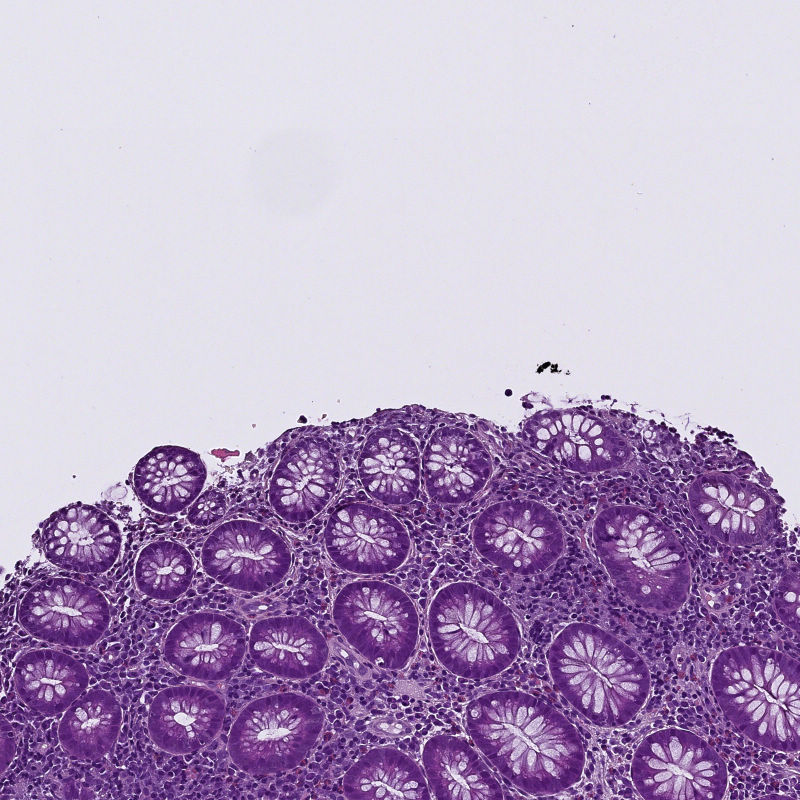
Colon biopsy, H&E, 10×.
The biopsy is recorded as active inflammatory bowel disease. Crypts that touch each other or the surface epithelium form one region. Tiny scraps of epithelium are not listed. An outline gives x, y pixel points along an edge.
Epithelium:
(55, 512) (43, 526) (41, 536) (51, 562) (84, 574) (104, 572) (115, 562) (121, 550) (121, 532) (102, 510) (76, 503)
(135, 465) (134, 490) (153, 510) (167, 514) (187, 510) (188, 523) (198, 527) (223, 517) (226, 497) (219, 490) (204, 489) (208, 473) (196, 453) (187, 448) (155, 448)
(316, 435) (295, 442) (285, 451) (270, 482) (271, 503) (282, 517) (294, 523) (319, 513) (336, 492) (341, 477) (341, 465) (332, 445)
(340, 504) (324, 532) (327, 551) (340, 567) (376, 575) (394, 570) (405, 560) (409, 538) (389, 512) (364, 502)
(358, 459) (366, 491) (393, 506) (405, 505) (416, 497) (422, 476) (433, 500) (446, 505) (467, 502) (483, 488) (492, 471) (483, 443) (457, 427) (437, 430) (422, 455) (406, 433) (395, 427) (381, 428) (367, 439)
(495, 504) (474, 526) (474, 543) (481, 554) (514, 574) (529, 576) (545, 570) (564, 546) (564, 535) (555, 516) (530, 500)
(524, 426) (523, 436) (534, 452) (561, 468) (607, 472) (631, 455) (626, 440) (609, 423) (581, 408) (537, 411)
(595, 523) (595, 548) (617, 588) (649, 609) (677, 609) (691, 581) (684, 545) (644, 509) (612, 506)
(691, 486) (689, 504) (702, 529) (719, 540) (735, 545) (767, 541) (779, 526) (777, 506) (752, 481) (728, 473) (711, 473)
(26, 594) (19, 620) (29, 632) (52, 643) (89, 646) (104, 634) (111, 619) (103, 595) (72, 578) (50, 577)
(159, 541) (140, 554) (135, 579) (142, 592) (167, 601) (180, 596) (191, 584) (194, 563) (189, 552) (180, 544)
(164, 647) (168, 662) (206, 682) (228, 677) (246, 651) (260, 668) (290, 679) (318, 672) (329, 654) (320, 632) (298, 616) (263, 619) (247, 640) (238, 623) (217, 612) (186, 617) (170, 633)
(218, 527) (202, 551) (203, 565) (211, 576) (234, 589) (259, 593) (287, 574) (290, 552) (273, 531) (248, 520)
(348, 585) (333, 609) (341, 632) (369, 660) (389, 669) (402, 667) (419, 636) (415, 607) (402, 591) (387, 583) (367, 580)
(453, 584) (439, 594) (429, 614) (429, 633) (437, 656) (448, 669) (466, 678) (479, 680) (495, 675) (512, 662) (520, 649) (517, 622) (509, 608) (485, 589) (472, 583)
(575, 623) (551, 648) (549, 665) (556, 686) (593, 723) (606, 728) (622, 725) (636, 715) (648, 695) (650, 676) (644, 661) (608, 631)
(799, 558) (781, 576) (774, 596) (774, 606) (780, 618) (787, 626) (799, 631)
(1, 714) (0, 714) (0, 774) (11, 762) (16, 751) (16, 736) (14, 730)
(23, 656) (15, 671) (15, 685) (22, 700) (31, 710) (42, 714) (65, 713) (59, 735) (74, 755) (93, 759) (105, 754) (116, 740) (122, 723) (117, 701) (103, 690) (89, 691) (86, 670) (66, 654) (35, 650)
(213, 691) (192, 685) (163, 691) (149, 713) (149, 729) (155, 741) (176, 753) (191, 752) (209, 743) (225, 714) (224, 703)
(314, 702) (284, 693) (248, 706) (235, 722) (229, 739) (235, 762) (255, 775) (296, 766) (312, 749) (323, 726) (324, 717)
(504, 794) (468, 743) (446, 735) (434, 737) (425, 746) (426, 775) (406, 755) (381, 747) (365, 755) (344, 780) (349, 799) (431, 799) (432, 791) (437, 799) (504, 799)
(469, 705) (469, 734) (512, 783) (534, 794) (551, 795) (580, 780) (585, 760) (580, 736) (541, 699) (503, 690)
(636, 752) (633, 781) (645, 799) (722, 799) (726, 791) (724, 761) (689, 731) (656, 732)
(725, 651) (711, 675) (724, 714) (766, 747) (799, 750) (799, 662) (758, 647)
(61, 787) (61, 793) (65, 799) (97, 799) (93, 790) (75, 780) (67, 779)
Epithelium makes up about 50% of the tissue, in 26 regions, 6 cut by the border.